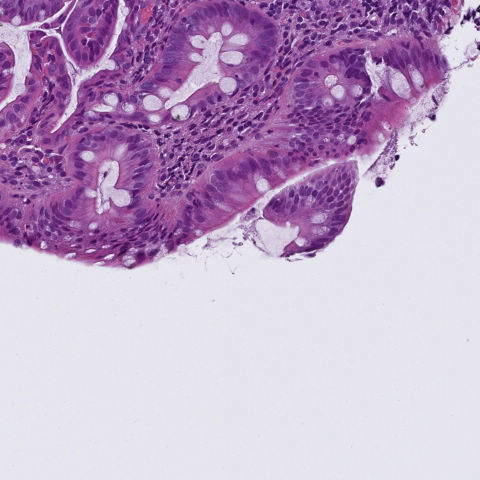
Colonic mucosa, H&E; the field is about 0.4 mm wide.
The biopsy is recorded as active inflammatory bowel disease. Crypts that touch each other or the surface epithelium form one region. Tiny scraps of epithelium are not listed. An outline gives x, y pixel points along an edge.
Epithelium makes up about 70% of the tissue, in 1 region, 1 cut by the border.
Epithelium:
0,239 131,270 193,243 266,199 264,217 295,232 284,257 321,251 350,219 359,159 399,131 408,111 450,66 437,42 414,37 353,43 315,55 292,78 257,145 222,161 179,201 158,203 153,198 158,157 143,134 101,127 71,136 99,122 139,123 160,131 214,116 244,94 274,56 280,39 275,23 234,1 197,3 164,39 151,73 130,88 133,26 145,0 0,0 0,24 40,25 28,34 30,67 13,99 17,61 0,41 0,148 24,126 46,75 54,89 38,139 50,148 69,143 65,182 44,199 23,202 0,186; excluding 217,37 219,39 219,50 217,54 217,67 220,74 219,79 205,84 186,98 174,102 174,96 182,89 192,74 201,65 205,49 197,42 209,42 214,37